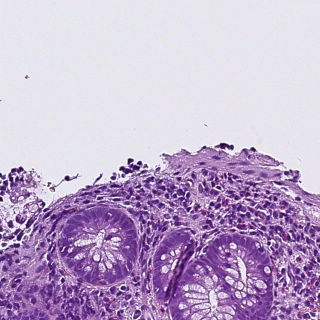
Colonic mucosa, H&E; the field is about 0.3 mm wide.
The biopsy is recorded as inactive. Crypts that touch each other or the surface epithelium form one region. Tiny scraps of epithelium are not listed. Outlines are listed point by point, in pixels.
Epithelium:
99,205 81,210 67,222 58,247 75,276 90,285 107,286 126,278 134,269 140,242 131,218 122,210
157,250 152,268 154,293 172,319 269,317 275,296 275,266 254,239 238,233 222,235 197,256 194,239 178,230 170,233
Epithelium makes up about 30% of the tissue, in 2 regions, 1 cut by the border.